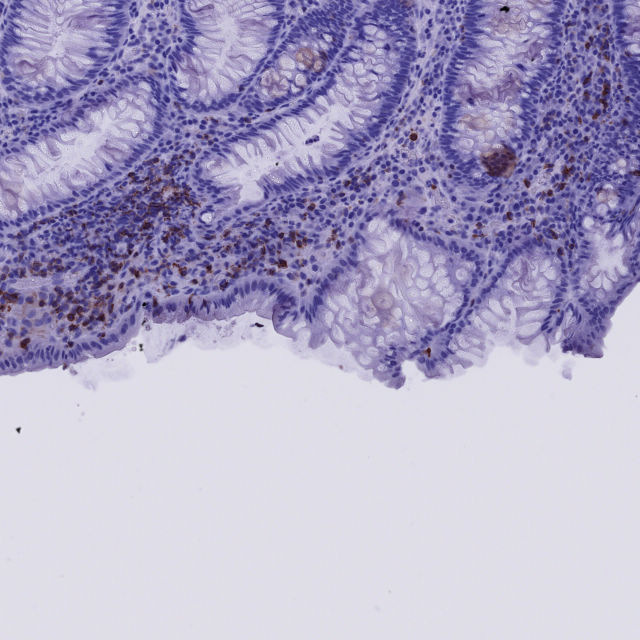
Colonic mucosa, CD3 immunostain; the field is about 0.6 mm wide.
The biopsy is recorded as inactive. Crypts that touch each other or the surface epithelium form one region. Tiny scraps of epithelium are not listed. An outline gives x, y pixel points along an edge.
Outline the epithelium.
160,82 143,71 129,74 0,149 0,241 89,196 144,156 168,122
639,0 611,0 625,98 587,175 572,262 557,245 529,237 474,297 485,267 479,252 374,208 306,296 283,279 254,278 206,297 148,299 111,331 0,348 0,377 103,359 154,325 210,326 246,314 310,350 343,348 393,390 407,381 406,363 443,379 482,361 499,338 596,357 639,282
14,103 41,105 90,84 120,47 135,0 12,0 0,70
198,237 212,239 242,213 338,177 379,137 417,56 415,0 322,0 280,45 288,0 177,0 180,43 169,58 169,84 187,110 268,113 323,81 297,106 200,156 192,172 205,198 194,223
569,0 465,0 438,132 457,189 487,190 526,145 541,91 562,58
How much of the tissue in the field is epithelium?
About 60%.